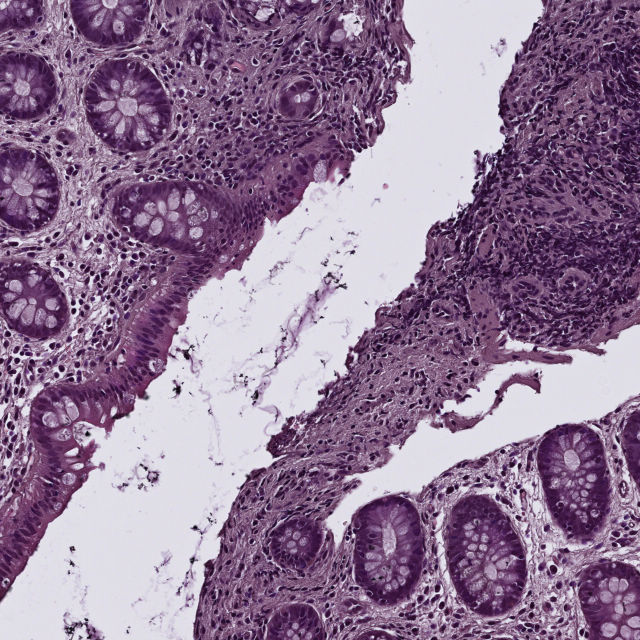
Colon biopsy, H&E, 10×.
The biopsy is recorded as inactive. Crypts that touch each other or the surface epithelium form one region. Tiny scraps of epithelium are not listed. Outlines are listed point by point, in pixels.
Epithelium:
0,57 0,112 18,121 44,116 58,96 53,70 40,57 29,53 9,52
0,0 0,34 6,31 32,28 38,25 43,18 45,10 42,0
70,0 73,21 81,34 106,48 138,38 151,8 150,0
111,60 92,75 86,86 87,120 108,147 145,153 169,132 172,105 157,77 135,58
208,5 196,13 204,28 189,31 180,54 187,63 213,75 223,69 229,45 222,39 223,20 217,7
224,0 242,24 260,32 327,9 330,0
309,80 300,80 281,91 278,108 284,116 298,122 313,115 319,104 320,96 315,85
327,17 322,27 321,48 323,50 332,48 337,55 342,55 345,47 344,39 348,34 345,25 336,17
15,147 0,154 0,218 30,234 55,219 62,192 58,173 44,157
335,138 328,137 276,170 252,193 223,193 193,181 124,186 112,195 109,210 120,229 178,257 149,291 109,371 81,385 50,387 33,402 29,429 34,462 17,506 0,532 0,603 48,526 88,478 95,447 81,442 86,427 110,430 127,416 174,355 173,341 196,293 213,277 240,267 261,240 266,224 290,215 311,184 348,173 353,155
4,260 0,264 3,319 27,337 47,340 58,336 70,318 67,300 48,270 28,260
396,495 368,503 353,521 355,575 366,595 381,607 412,596 426,558 426,536 419,513 408,500
468,495 449,517 447,566 468,608 482,617 497,618 520,603 529,574 528,556 511,518 490,498
565,424 551,430 539,447 538,474 555,524 568,538 586,542 605,527 611,480 596,432 584,424
639,411 628,420 623,431 623,451 639,491
266,639 327,639 322,620 311,607 290,604 275,614
297,517 285,521 271,534 270,551 281,566 306,570 317,557 323,533 317,522 308,517
592,563 582,573 578,592 588,638 639,639 639,573 629,565 606,559
Epithelium makes up about 30% of the tissue, in 18 regions, 10 cut by the border.